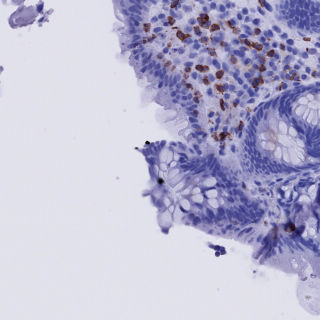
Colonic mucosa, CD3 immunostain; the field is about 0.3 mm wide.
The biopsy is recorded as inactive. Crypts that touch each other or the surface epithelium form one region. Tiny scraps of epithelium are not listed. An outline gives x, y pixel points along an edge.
Epithelium makes up about 55% of the tissue, in 2 regions, 2 cut by the border.
Epithelium:
111,0 120,56 177,136 143,149 147,191 161,227 182,223 249,246 259,265 319,289 319,178 295,185 285,199 283,223 271,224 245,187 247,181 319,167 319,84 259,106 238,158 219,157 208,141 201,93 164,57 151,32 151,14 163,0
276,7 276,16 283,25 301,34 319,33 319,0 281,0